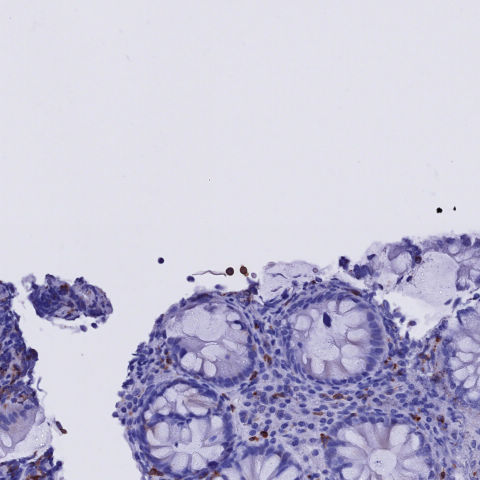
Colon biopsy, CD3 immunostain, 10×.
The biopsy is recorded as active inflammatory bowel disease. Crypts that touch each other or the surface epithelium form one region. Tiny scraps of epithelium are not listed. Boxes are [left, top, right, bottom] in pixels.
Epithelium:
[387, 234, 479, 292]
[137, 378, 306, 479]
[159, 293, 257, 388]
[275, 291, 385, 387]
[440, 298, 479, 416]
[0, 396, 48, 461]
[324, 413, 438, 479]
Epithelium makes up about 45% of the tissue, in 7 regions, 5 cut by the border.